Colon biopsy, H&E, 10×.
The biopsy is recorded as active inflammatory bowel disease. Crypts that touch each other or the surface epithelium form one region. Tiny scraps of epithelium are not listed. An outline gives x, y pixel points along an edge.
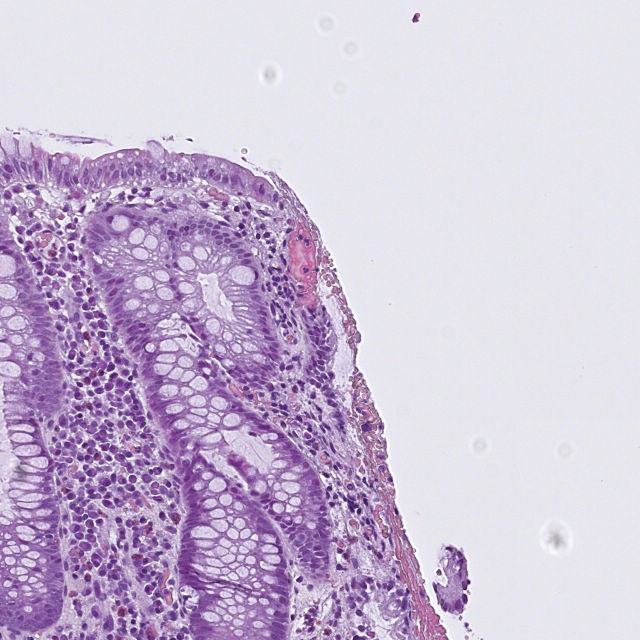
Epithelium makes up about 50% of the tissue, in 5 regions, 3 cut by the border.
Epithelium:
(226, 158) (132, 148) (81, 159) (31, 143) (25, 150) (17, 140) (12, 151) (1, 149) (0, 345) (9, 350) (5, 360) (18, 369) (3, 391) (5, 426) (17, 462) (6, 491) (12, 509) (0, 511) (2, 626) (29, 633) (50, 628) (61, 616) (66, 591) (55, 467) (40, 426) (42, 417) (60, 409) (66, 385) (54, 321) (13, 238) (4, 192) (14, 184) (35, 183) (81, 201) (131, 183) (179, 189) (202, 180) (263, 205) (281, 204) (281, 195) (266, 179)
(105, 207) (83, 251) (182, 483) (178, 595) (193, 639) (288, 639) (293, 583) (274, 522) (318, 585) (334, 525) (304, 455) (225, 380) (269, 389) (283, 356) (257, 260) (212, 215); excluding (245, 433) (253, 437) (260, 445) (271, 446) (272, 460) (267, 464) (265, 472) (261, 472) (258, 466) (251, 464) (244, 455) (231, 448) (232, 444); excluding (199, 273) (217, 275) (218, 286) (232, 304) (231, 312) (234, 317) (232, 321) (220, 317) (207, 308) (202, 286) (197, 280)
(308, 307) (301, 312) (301, 319) (312, 352) (303, 372) (312, 386) (321, 393) (324, 418) (336, 432) (343, 433) (348, 425) (340, 392) (334, 385) (336, 376) (333, 371) (338, 337) (326, 309)
(345, 585) (347, 628) (344, 639) (380, 639) (373, 630) (375, 622) (364, 612) (364, 606) (371, 602) (378, 604) (380, 616) (385, 621) (396, 620) (388, 630) (390, 636) (407, 638) (410, 604) (407, 593) (397, 582) (359, 575)
(448, 545) (444, 555) (439, 559) (447, 583) (442, 585) (434, 582) (432, 588) (441, 609) (457, 616) (464, 611) (470, 593) (468, 586) (471, 582) (468, 578) (467, 559) (464, 553)